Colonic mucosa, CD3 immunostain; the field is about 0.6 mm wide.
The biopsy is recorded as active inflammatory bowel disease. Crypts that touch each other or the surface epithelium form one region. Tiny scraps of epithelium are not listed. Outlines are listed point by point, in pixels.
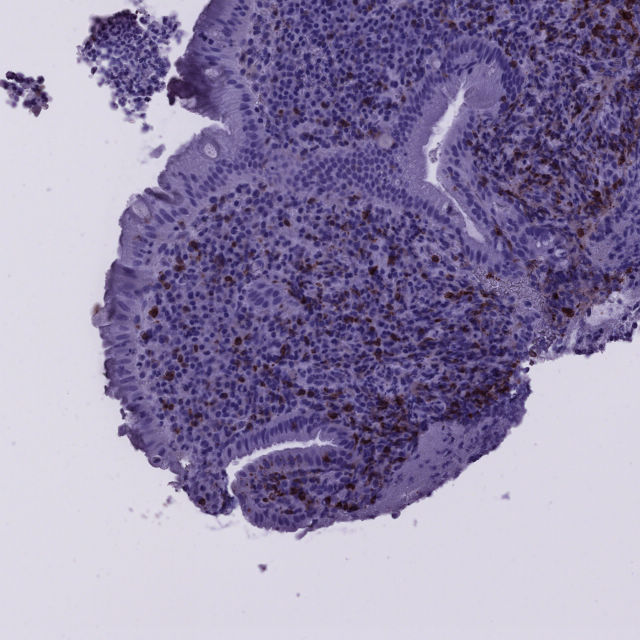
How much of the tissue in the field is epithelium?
About 25%.
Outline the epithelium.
(480, 39) (450, 36) (431, 52) (399, 110) (358, 143) (293, 154) (262, 134) (254, 98) (235, 69) (254, 0) (211, 0) (170, 92) (185, 110) (218, 124) (183, 145) (158, 186) (124, 211) (117, 258) (106, 275) (103, 304) (92, 317) (104, 349) (103, 392) (120, 406) (117, 435) (156, 467) (179, 475) (190, 470) (138, 373) (140, 312) (162, 243) (215, 194) (241, 181) (375, 201) (425, 217) (454, 237) (464, 258) (501, 281) (519, 279) (557, 248) (563, 235) (531, 225) (521, 206) (482, 178) (473, 162) (480, 128) (507, 112) (522, 89) (525, 70); excluding (463, 91) (464, 101) (460, 106) (458, 113) (454, 117) (452, 125) (448, 129) (443, 139) (437, 144) (437, 146) (434, 149) (430, 150) (428, 147) (431, 143) (432, 138) (439, 133) (440, 130) (439, 123) (443, 120) (449, 107) (457, 99) (459, 92)
(248, 287) (246, 299) (251, 306) (258, 310) (268, 312) (284, 309) (288, 305) (288, 298) (285, 293) (264, 280) (256, 281)
(349, 431) (326, 415) (296, 414) (230, 439) (219, 450) (216, 466) (224, 470) (237, 461) (266, 450) (266, 454) (249, 462) (235, 474) (231, 490) (249, 523) (265, 530) (292, 532) (307, 524) (310, 513) (263, 505) (257, 500) (257, 494) (276, 473) (345, 468) (356, 452) (356, 442)